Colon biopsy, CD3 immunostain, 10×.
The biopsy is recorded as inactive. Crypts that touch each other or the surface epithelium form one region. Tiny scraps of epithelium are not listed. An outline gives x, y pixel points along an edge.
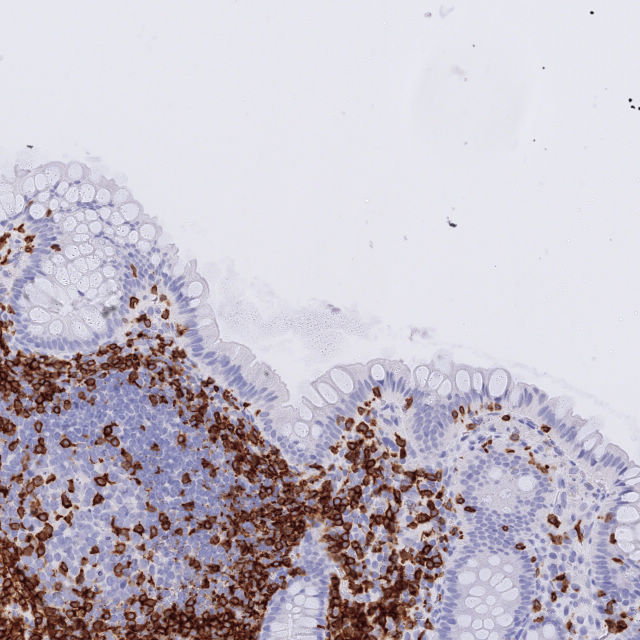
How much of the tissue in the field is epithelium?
About 40%.
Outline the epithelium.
0,176 5,215 0,231 21,233 28,242 26,263 13,280 6,305 20,346 54,355 97,350 134,321 143,302 161,295 174,309 177,334 190,357 252,408 266,437 307,471 330,463 364,410 387,399 399,403 406,430 424,456 439,452 479,413 526,416 607,485 607,510 591,546 590,583 605,619 622,621 634,614 639,605 639,465 598,429 589,431 588,419 576,416 561,397 516,382 501,366 450,361 442,368 444,357 439,355 411,369 402,359 379,357 337,364 311,383 320,406 315,397 306,397 302,408 288,403 287,384 269,364 257,361 246,345 220,337 207,302 209,284 197,271 197,260 190,259 180,273 174,271 179,249 174,243 159,243 163,230 157,217 145,213 124,185 101,173 93,179 92,170 75,160 34,168 18,162 10,178
484,447 457,479 466,531 443,575 432,639 570,639 560,618 539,613 531,546 547,527 554,481 531,457
313,534 305,535 266,611 259,639 324,638 331,566